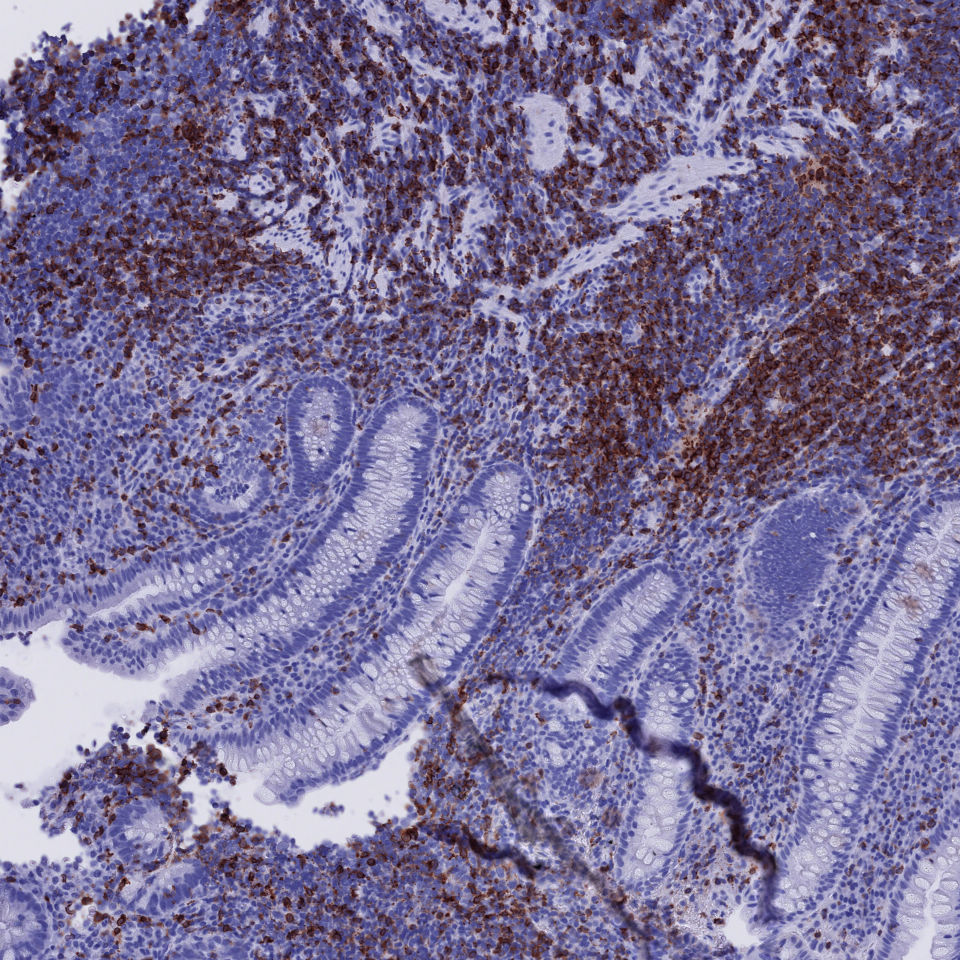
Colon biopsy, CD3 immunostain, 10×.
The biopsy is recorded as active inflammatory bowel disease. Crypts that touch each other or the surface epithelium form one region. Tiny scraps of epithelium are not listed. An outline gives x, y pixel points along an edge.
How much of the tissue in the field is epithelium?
About 20%.
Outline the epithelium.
0,295 0,369 8,369 13,365 15,359 7,333 9,325 0,306
72,366 56,367 42,380 41,393 36,401 36,410 39,415 49,421 63,420 76,411 81,395 82,377
332,377 304,380 287,403 293,493 301,501 316,495 339,468 354,435 352,397
534,484 514,463 486,469 453,507 414,568 398,610 370,642 292,709 249,729 194,730 178,721 298,654 396,563 417,526 440,415 425,401 401,396 373,415 342,499 302,554 255,598 138,641 122,636 224,586 265,550 284,519 190,551 144,553 94,581 67,582 37,603 0,606 0,635 62,622 67,627 59,643 72,660 131,680 156,676 202,651 197,667 170,675 157,699 142,701 137,718 163,726 166,744 181,754 204,743 232,771 264,767 253,798 292,809 389,747 454,679 522,564 537,509
271,473 263,468 251,478 201,481 193,493 198,514 206,521 217,524 232,523 247,517 271,492 274,486
959,491 935,493 911,515 843,636 802,737 793,829 765,876 742,892 740,914 757,942 719,959 824,959 785,927 847,871 875,779 959,602
852,496 823,492 791,501 758,530 745,564 743,605 771,652 782,653 795,638 831,563 834,538 858,517
675,569 656,563 616,587 565,645 533,702 533,740 542,773 555,794 567,794 580,780 586,743 606,720 613,697 681,607 687,585
0,665 0,687 7,691 11,697 7,706 0,707 0,727 15,722 16,719 21,719 35,702 37,696 35,687 28,677 14,672 5,665
683,644 659,656 638,689 627,721 642,759 619,836 617,881 634,895 648,894 663,883 693,817 694,796 710,776 700,744 692,741 700,668
0,877 0,959 34,959 49,939 47,917 29,893 13,880
138,796 111,823 110,837 125,865 114,899 132,912 158,916 191,898 206,866 195,857 173,859 180,830 163,800
959,795 908,864 868,959 904,959 930,919 935,923 931,958 959,959
249,955 238,942 211,934 180,943 165,959 249,959